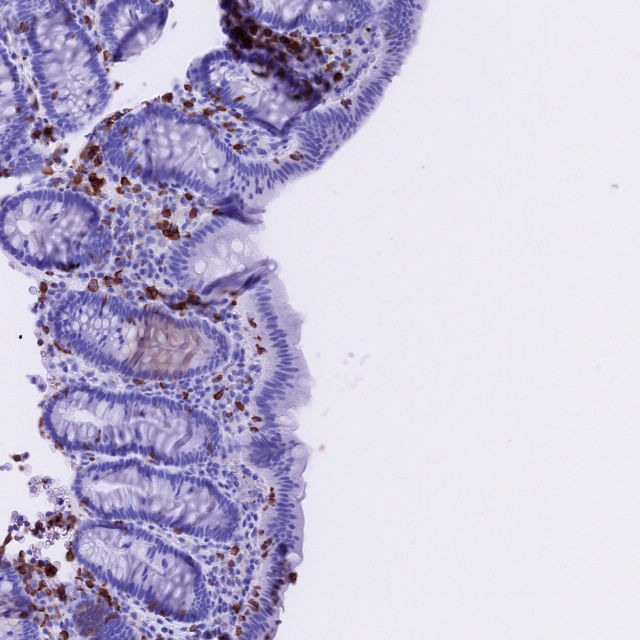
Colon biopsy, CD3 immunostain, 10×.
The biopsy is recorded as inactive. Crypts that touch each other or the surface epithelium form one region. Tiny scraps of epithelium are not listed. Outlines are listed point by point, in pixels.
Epithelium:
(0, 42) (0, 174) (30, 174) (39, 171) (44, 164) (29, 139) (34, 108) (17, 68)
(15, 0) (14, 23) (26, 34) (31, 47) (32, 71) (46, 114) (61, 132) (76, 134) (101, 115) (112, 98) (99, 49) (65, 0)
(428, 0) (390, 0) (378, 12) (366, 0) (220, 0) (230, 29) (265, 24) (336, 35) (366, 29) (382, 33) (380, 58) (350, 97) (323, 109) (315, 108) (312, 89) (270, 52) (222, 49) (200, 61) (196, 77) (205, 96) (275, 136) (294, 137) (293, 151) (285, 158) (244, 160) (207, 119) (165, 102) (151, 103) (106, 132) (104, 156) (122, 174) (163, 188) (174, 183) (209, 200) (210, 216) (169, 250) (167, 273) (189, 292) (233, 293) (241, 299) (265, 348) (265, 375) (254, 399) (252, 427) (233, 442) (196, 407) (86, 384) (51, 395) (40, 422) (53, 445) (69, 453) (138, 453) (173, 466) (239, 453) (264, 476) (270, 495) (261, 531) (263, 569) (247, 610) (221, 639) (274, 639) (285, 593) (296, 582) (296, 568) (304, 558) (303, 474) (310, 449) (295, 432) (296, 413) (311, 395) (311, 374) (299, 344) (303, 323) (287, 303) (278, 266) (258, 252) (251, 236) (264, 225) (268, 203) (321, 168) (378, 108) (417, 42)
(164, 4) (155, 0) (114, 0) (100, 14) (100, 29) (114, 60) (125, 62) (162, 36) (168, 19)
(2, 204) (0, 244) (28, 266) (72, 271) (98, 265) (111, 253) (112, 237) (100, 211) (83, 195) (39, 189)
(50, 315) (58, 344) (103, 372) (134, 380) (192, 379) (230, 355) (226, 335) (205, 321) (99, 291) (70, 292)
(82, 467) (72, 490) (104, 520) (88, 521) (73, 536) (77, 563) (162, 617) (181, 623) (207, 618) (212, 601) (199, 565) (157, 535) (124, 521) (142, 520) (190, 537) (228, 542) (240, 528) (236, 505) (207, 479) (137, 460)
(0, 554) (0, 639) (41, 639) (33, 605) (15, 568)
(75, 608) (74, 623) (88, 639) (139, 639) (127, 620) (102, 604) (86, 600)
Epithelium makes up about 65% of the tissue, in 9 regions, 7 cut by the border.